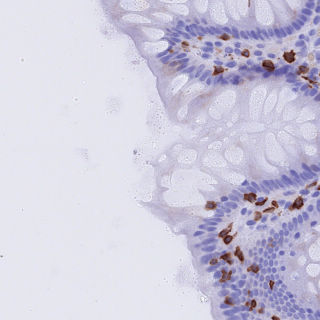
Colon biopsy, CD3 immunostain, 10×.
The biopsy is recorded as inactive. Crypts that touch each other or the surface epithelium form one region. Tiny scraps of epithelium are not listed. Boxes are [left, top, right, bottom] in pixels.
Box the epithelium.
[99, 0, 319, 319]
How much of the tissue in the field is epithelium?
About 85%.